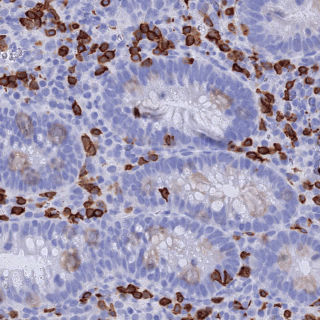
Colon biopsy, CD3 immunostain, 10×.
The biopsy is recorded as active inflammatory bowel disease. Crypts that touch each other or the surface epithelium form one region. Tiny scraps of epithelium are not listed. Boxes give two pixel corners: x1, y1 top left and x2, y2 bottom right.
Epithelium:
x1=0 y1=104 x2=82 y2=194
x1=0 y1=57 x2=300 y2=307
x1=88 y1=0 x2=183 y2=22
x1=239 y1=0 x2=319 y2=56
x1=254 y1=231 x2=319 y2=305
Epithelium makes up about 55% of the tissue, in 5 regions, 5 cut by the border.